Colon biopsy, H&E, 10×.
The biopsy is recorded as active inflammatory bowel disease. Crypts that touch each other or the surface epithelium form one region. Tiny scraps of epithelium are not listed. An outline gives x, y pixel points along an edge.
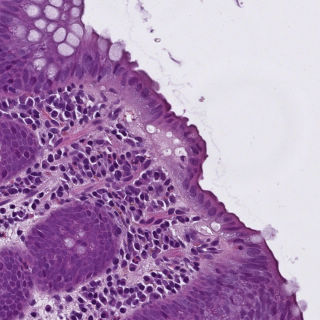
Epithelium:
0,119 0,184 22,172 41,154 35,135 22,124
0,0 0,96 87,85 121,99 185,201 230,243 179,294 124,319 304,319 263,234 202,187 208,151 198,129 172,109 122,43 83,21 85,0
110,214 92,203 69,204 37,223 22,245 0,248 0,319 22,317 35,295 66,292 100,276 121,241
Epithelium makes up about 55% of the tissue, in 3 regions, 3 cut by the border.